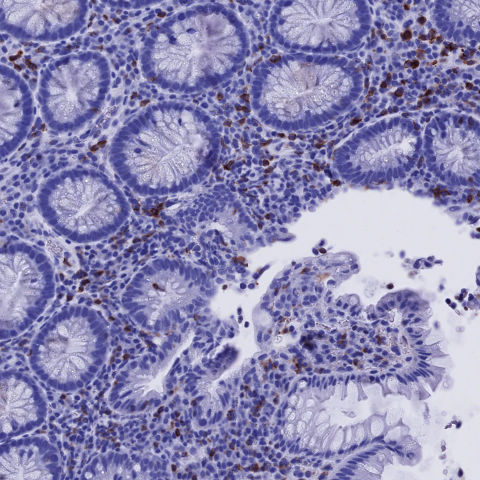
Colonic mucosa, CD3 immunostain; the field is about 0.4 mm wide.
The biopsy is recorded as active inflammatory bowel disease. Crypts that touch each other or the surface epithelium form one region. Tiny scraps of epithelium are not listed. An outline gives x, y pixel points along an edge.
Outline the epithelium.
0,64 0,161 21,144 33,119 33,99 27,85 16,72
0,0 0,29 20,40 55,42 86,23 87,0 42,0 45,6 40,9 29,0
99,53 83,51 52,62 43,73 38,100 54,131 74,132 102,109 111,85 110,65
202,109 162,102 126,121 110,147 116,172 147,196 172,195 199,184 222,149 220,129
244,25 220,4 181,12 154,28 145,40 143,72 153,83 174,92 193,93 227,82 249,50
365,0 276,4 269,31 293,53 270,58 255,72 252,106 266,124 280,131 308,131 337,118 362,91 359,70 336,55 355,48 367,34 372,17; excluding 266,98 267,94 271,92 275,86 279,85 282,80 287,81 292,86 297,87 303,92 301,96 297,96 291,100 287,97 273,97 270,101 268,101
479,122 447,113 423,129 414,121 394,117 357,133 333,153 332,162 352,186 376,189 406,177 423,152 426,166 442,181 477,187; excluding 415,140 411,145 413,149 407,154 397,153 393,155 389,153 383,156 374,158 371,152 372,150 378,151 384,148 387,148 392,142 398,144 404,138 411,137
435,1 432,18 442,34 453,40 479,42 479,0
26,243 0,245 0,289 8,289 15,282 6,274 7,268 15,273 22,272 19,287 7,308 0,293 0,340 19,337 43,312 54,294 51,263 41,251
42,187 38,206 56,232 78,243 109,237 129,215 124,193 108,176 93,169 71,169
175,210 175,218 185,228 221,246 245,248 258,232 233,192 221,184 196,192
0,372 0,479 60,479 56,449 41,437 21,438 47,414 41,391 19,369
85,306 71,306 55,315 29,352 36,373 63,392 87,385 106,359 109,332 96,312
208,272 181,260 158,259 144,267 127,287 122,306 160,342 116,377 110,403 118,411 149,411 173,393 175,380 171,375 162,381 160,392 147,391 146,384 168,365 191,334 203,336 214,329 216,318 211,303 217,286
230,346 204,358 187,371 185,390 189,413 201,426 211,426 223,421 228,412 236,406 240,376 234,372 223,378 233,366 233,349
419,291 404,288 392,292 364,311 368,320 393,320 396,315 401,316 400,325 412,351 408,367 381,374 301,374 288,389 276,414 274,436 281,449 323,459 350,455 331,479 382,479 385,468 396,461 403,466 412,466 421,460 422,447 411,434 410,427 402,420 388,426 385,416 377,411 364,422 352,426 349,443 345,428 335,431 327,422 316,424 323,409 322,403 334,394 337,385 345,389 350,382 358,387 379,384 385,396 399,394 409,398 414,395 418,401 429,395 422,380 433,389 437,387 445,369 433,365 432,360 445,354 438,341 427,342 432,332 428,326 430,300
79,479 169,479 169,473 156,457 109,453 83,462
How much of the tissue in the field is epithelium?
About 45%.